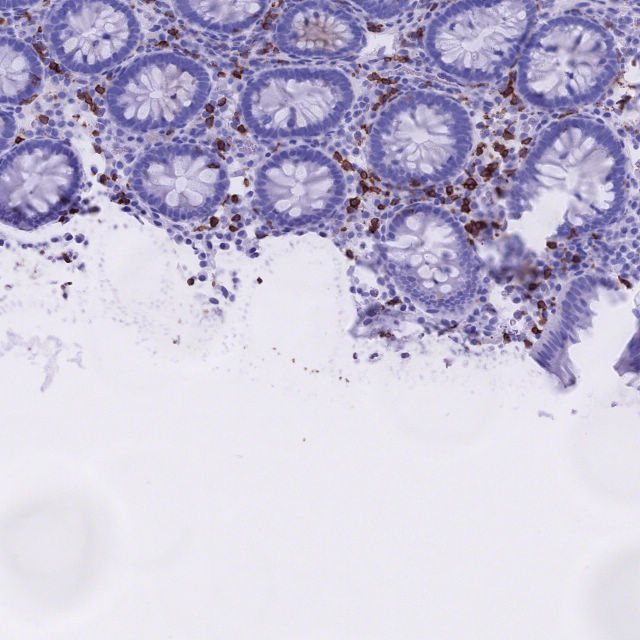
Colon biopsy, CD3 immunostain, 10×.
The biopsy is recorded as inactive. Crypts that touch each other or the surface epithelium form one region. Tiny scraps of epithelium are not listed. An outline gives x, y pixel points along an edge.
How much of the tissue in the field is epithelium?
About 50%.
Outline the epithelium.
0,110 0,154 8,146 15,131 14,120 9,114
0,36 0,104 25,105 42,87 39,60 25,43
47,20 45,27 56,56 69,69 84,75 99,73 125,59 140,32 135,14 119,0 66,0
205,70 169,52 138,58 109,87 108,111 120,126 135,133 177,129 199,112 208,97 210,80
174,4 192,24 219,34 235,34 253,25 265,12 269,0 174,0
240,109 249,129 261,138 312,137 341,121 354,91 349,79 334,69 278,68 262,73 247,86
276,29 280,49 296,57 341,58 359,51 364,38 352,15 321,0 305,0 289,8
350,0 372,17 378,19 390,19 402,14 406,10 411,0
444,95 411,92 380,115 367,145 367,161 379,176 401,188 447,180 461,169 473,143 472,124 465,110
426,32 426,50 445,73 483,83 516,67 519,94 545,110 593,102 620,72 615,42 602,26 572,14 538,26 534,0 461,0
591,120 567,119 540,136 507,192 506,205 512,219 519,220 524,212 531,211 543,190 554,189 572,197 554,234 561,240 606,227 622,211 627,195 628,157 614,134
67,146 32,140 18,145 0,162 2,222 34,229 53,220 72,201 81,184 82,166
132,166 128,180 134,192 175,221 209,216 221,204 229,186 222,162 208,150 188,144 154,148
293,148 258,169 255,205 268,223 302,228 328,218 341,204 346,184 337,165 324,154
402,209 373,248 382,268 431,313 464,314 481,289 483,264 474,243 441,207 416,204
616,277 589,273 573,280 560,301 556,316 531,350 533,360 561,391 565,389 566,382 574,378 568,349 581,341 579,332 588,332 596,315 590,305 599,300 601,292 612,305 627,300 627,294
636,306 632,310 635,317 635,331 625,346 617,370 621,376 626,374 632,376 628,383 638,391 639,395 639,307